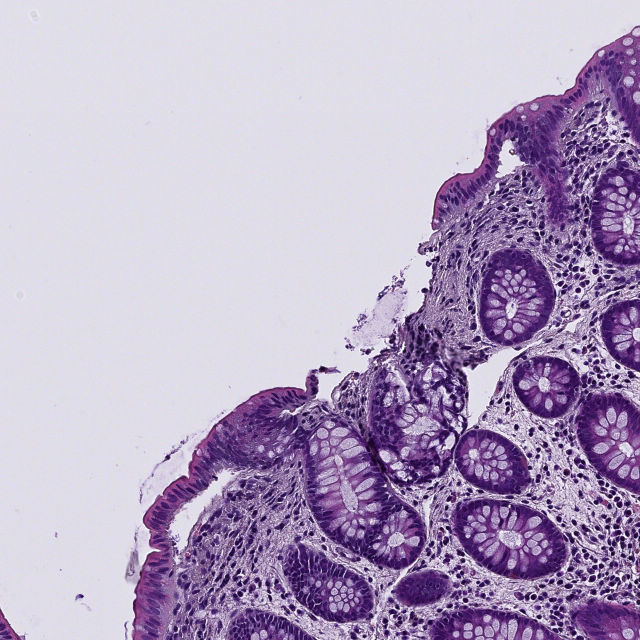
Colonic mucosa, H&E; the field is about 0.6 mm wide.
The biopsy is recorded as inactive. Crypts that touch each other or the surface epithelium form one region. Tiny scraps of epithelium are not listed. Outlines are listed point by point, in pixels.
Epithelium makes up about 50% of the tissue, in 13 regions, 8 cut by the border.
Epithelium:
(639, 25) (599, 50) (563, 93) (537, 97) (497, 120) (486, 133) (480, 164) (471, 172) (452, 177) (439, 190) (433, 205) (433, 229) (442, 230) (491, 190) (497, 182) (502, 165) (500, 154) (506, 142) (510, 143) (510, 152) (536, 172) (549, 220) (558, 226) (564, 224) (571, 212) (568, 175) (558, 150) (559, 134) (565, 124) (591, 99) (606, 97) (613, 102) (639, 146)
(520, 249) (504, 249) (490, 258) (479, 294) (481, 330) (505, 348) (530, 341) (546, 325) (556, 301) (545, 269)
(621, 162) (603, 174) (592, 195) (591, 236) (605, 259) (639, 265) (639, 172)
(528, 464) (519, 448) (488, 429) (463, 432) (465, 383) (441, 351) (424, 351) (381, 370) (369, 394) (368, 424) (360, 428) (330, 415) (309, 426) (296, 410) (318, 393) (314, 375) (303, 387) (260, 392) (211, 430) (195, 449) (187, 473) (157, 497) (143, 518) (151, 550) (135, 589) (132, 639) (163, 639) (176, 592) (171, 526) (224, 471) (266, 472) (300, 459) (307, 502) (325, 535) (376, 566) (398, 571) (420, 556) (428, 538) (424, 520) (393, 483) (429, 483) (444, 476) (453, 461) (472, 485) (514, 495) (528, 484)
(533, 357) (524, 361) (512, 378) (512, 386) (518, 399) (538, 417) (548, 420) (561, 417) (576, 400) (579, 376) (570, 364) (560, 358)
(625, 300) (605, 313) (601, 335) (615, 360) (639, 372) (639, 300)
(453, 515) (455, 534) (468, 554) (497, 575) (531, 581) (558, 571) (567, 559) (559, 529) (529, 506) (475, 499)
(593, 395) (576, 418) (581, 446) (600, 474) (639, 494) (639, 410) (617, 393)
(227, 639) (316, 639) (286, 618) (264, 609) (243, 611) (230, 623)
(288, 550) (282, 562) (283, 575) (303, 606) (327, 621) (355, 623) (369, 615) (375, 600) (362, 576) (303, 544)
(450, 584) (445, 576) (435, 571) (415, 573) (402, 580) (396, 588) (396, 596) (408, 606) (424, 607) (439, 602) (448, 593)
(430, 632) (432, 639) (563, 639) (532, 618) (485, 608) (449, 612)
(576, 613) (579, 625) (592, 639) (639, 639) (639, 611) (593, 600) (581, 606)